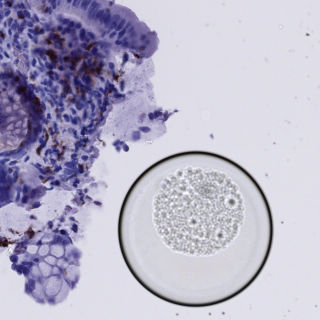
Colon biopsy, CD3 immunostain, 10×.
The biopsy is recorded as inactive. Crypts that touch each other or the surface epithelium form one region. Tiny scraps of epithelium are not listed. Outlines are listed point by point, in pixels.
Epithelium:
0,68 0,156 19,157 43,130 43,108 18,75
30,0 44,13 68,13 80,18 123,52 150,58 157,47 155,34 131,10 112,0
0,163 0,207 12,201 13,180
32,232 15,248 17,269 33,300 57,304 79,283 79,251 64,234
Epithelium makes up about 20% of the tissue, in 4 regions, 3 cut by the border.